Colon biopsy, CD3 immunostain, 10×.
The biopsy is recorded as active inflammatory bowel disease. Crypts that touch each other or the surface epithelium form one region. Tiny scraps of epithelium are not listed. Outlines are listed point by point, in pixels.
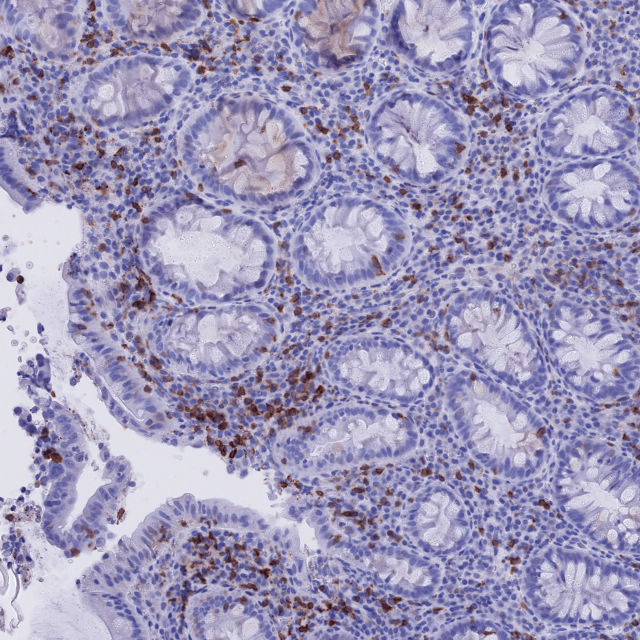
Epithelium:
(0, 0) (0, 27) (12, 37) (31, 45) (49, 60) (64, 60) (73, 51) (80, 35) (78, 0)
(188, 69) (176, 60) (148, 56) (109, 63) (87, 78) (81, 107) (100, 126) (143, 123) (183, 93) (190, 83)
(106, 0) (111, 22) (136, 39) (169, 40) (197, 23) (199, 0)
(187, 127) (181, 154) (188, 171) (238, 202) (284, 202) (315, 174) (316, 159) (299, 124) (270, 102) (224, 98)
(221, 1) (232, 13) (238, 17) (244, 18) (248, 21) (259, 21) (279, 11) (288, 0)
(303, 0) (292, 27) (303, 57) (326, 70) (360, 62) (377, 33) (379, 8) (375, 0)
(389, 97) (368, 125) (370, 144) (379, 161) (398, 177) (415, 184) (438, 183) (461, 163) (467, 145) (460, 118) (435, 97) (418, 92)
(398, 0) (389, 36) (406, 59) (431, 72) (447, 72) (468, 58) (475, 31) (468, 0)
(509, 0) (493, 14) (485, 32) (487, 63) (506, 92) (539, 96) (578, 71) (584, 34) (573, 18) (548, 0)
(606, 88) (567, 98) (541, 127) (541, 143) (553, 158) (590, 158) (556, 170) (545, 187) (556, 216) (582, 230) (622, 225) (639, 207) (639, 178) (613, 158) (633, 142) (636, 114) (628, 101)
(0, 132) (0, 186) (13, 202) (24, 211) (31, 212) (38, 208) (40, 198) (25, 178) (12, 149)
(73, 252) (60, 273) (67, 286) (67, 334) (77, 347) (68, 369) (68, 382) (76, 386) (85, 376) (96, 389) (96, 397) (124, 430) (146, 440) (161, 441) (177, 427) (177, 421) (141, 381) (101, 326) (81, 257)
(156, 203) (141, 223) (143, 259) (163, 289) (198, 305) (152, 318) (148, 348) (185, 376) (221, 379) (256, 368) (280, 340) (281, 326) (265, 308) (229, 302) (265, 285) (274, 240) (256, 220) (195, 194); excluding (160, 239) (168, 235) (179, 238) (187, 233) (199, 233) (203, 230) (204, 220) (215, 219) (218, 225) (212, 233) (223, 239) (227, 248) (238, 250) (244, 258) (231, 270) (219, 269) (214, 274) (215, 280) (206, 282) (193, 278) (183, 264) (167, 261) (159, 248)
(404, 220) (386, 204) (347, 197) (326, 203) (301, 228) (294, 243) (299, 274) (325, 288) (346, 288) (387, 275) (408, 245)
(638, 251) (627, 261) (624, 268) (624, 278) (627, 283) (635, 291) (639, 293) (639, 251)
(36, 354) (18, 368) (17, 389) (37, 405) (43, 423) (58, 441) (62, 472) (44, 502) (42, 528) (50, 544) (69, 556) (78, 556) (104, 543) (107, 526) (132, 485) (132, 470) (124, 458) (103, 446) (100, 458) (104, 483) (82, 512) (68, 521) (78, 499) (79, 478) (90, 460) (86, 425) (58, 393) (61, 388) (50, 357)
(328, 354) (334, 380) (367, 397) (410, 404) (424, 396) (435, 380) (435, 370) (425, 355) (384, 336) (350, 338)
(451, 303) (443, 316) (443, 327) (456, 351) (521, 390) (544, 383) (547, 365) (543, 347) (510, 301) (493, 290) (474, 289)
(452, 379) (448, 408) (471, 452) (506, 478) (536, 474) (545, 463) (550, 438) (535, 412) (487, 377) (463, 372)
(555, 303) (545, 334) (552, 364) (564, 382) (597, 401) (614, 401) (628, 393) (639, 376) (639, 355) (630, 337) (600, 309) (566, 300)
(80, 591) (85, 607) (99, 619) (110, 639) (147, 639) (142, 623) (125, 599) (127, 588) (184, 528) (200, 524) (248, 529) (266, 536) (291, 560) (301, 577) (311, 573) (298, 530) (303, 522) (313, 529) (322, 555) (348, 563) (387, 591) (404, 598) (429, 596) (437, 588) (440, 574) (427, 560) (404, 549) (360, 543) (341, 534) (324, 505) (309, 497) (291, 494) (273, 504) (274, 508) (281, 508) (280, 512) (265, 515) (219, 498) (196, 498) (186, 493) (154, 510) (131, 536) (123, 538) (115, 550) (94, 564) (81, 580)
(281, 459) (289, 468) (306, 474) (362, 462) (400, 461) (416, 446) (418, 431) (409, 417) (396, 411) (343, 407) (291, 433) (282, 444)
(435, 485) (422, 491) (413, 500) (406, 514) (405, 526) (424, 551) (434, 556) (446, 556) (459, 551) (467, 543) (470, 522) (466, 508) (449, 489)
(569, 444) (559, 454) (553, 479) (558, 506) (591, 542) (611, 552) (639, 553) (639, 466) (600, 441)
(191, 611) (196, 639) (278, 639) (261, 610) (245, 596) (213, 593) (201, 598)
(511, 639) (497, 624) (485, 619) (461, 622) (449, 627) (435, 639)
(526, 570) (528, 598) (541, 618) (555, 624) (619, 627) (639, 603) (638, 573) (580, 551) (552, 548)
Epithelium makes up about 45% of the tissue, in 27 regions, 15 cut by the border.